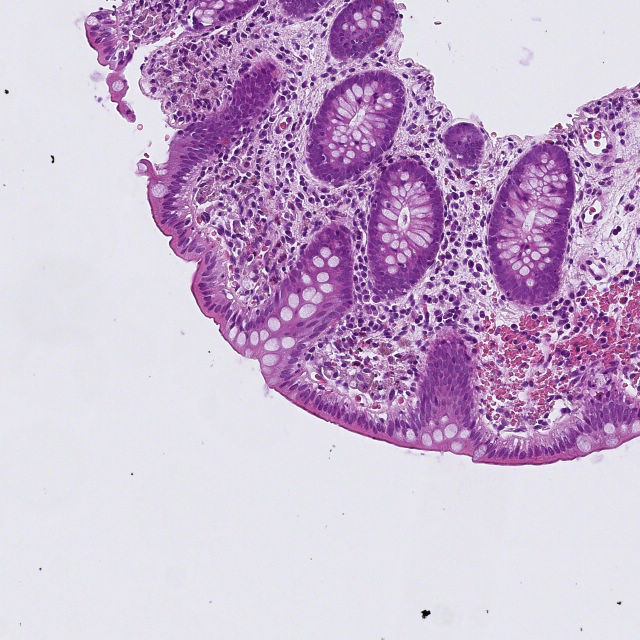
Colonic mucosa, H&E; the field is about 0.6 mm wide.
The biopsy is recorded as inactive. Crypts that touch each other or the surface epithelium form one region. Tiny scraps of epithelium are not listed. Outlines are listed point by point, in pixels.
Epithelium makes up about 40% of the tissue, in 9 regions, 4 cut by the border.
Epithelium:
101,9 86,19 84,24 86,37 96,52 99,63 110,70 107,83 111,100 117,105 120,114 134,121 135,114 124,102 128,84 123,73 132,55 119,41 118,29 112,13 107,9
136,163 135,173 147,177 147,198 155,223 169,238 174,253 196,264 191,288 201,311 234,350 255,351 267,385 303,410 351,432 409,450 450,452 496,466 571,461 639,437 639,398 610,380 592,390 568,418 546,433 504,437 495,433 478,412 476,362 465,342 454,334 432,344 419,387 403,405 370,410 348,395 313,381 304,367 303,354 354,302 354,255 347,228 332,224 319,233 274,294 252,309 232,295 224,252 195,223 192,207 198,172 252,124 274,97 281,74 275,62 264,59 236,83 218,112 180,131 164,162 141,158
192,28 197,33 218,29 244,16 261,0 192,0 189,5
282,8 288,15 301,19 316,13 328,0 282,0
393,74 359,73 325,96 306,146 306,162 316,178 327,184 349,180 391,147 407,103 405,88
392,2 355,0 349,4 331,27 329,48 332,54 342,61 355,60 382,45 391,35 399,15
458,123 448,129 444,136 444,144 456,163 468,167 477,163 482,157 485,141 477,127 471,123
412,160 398,161 382,173 370,205 370,269 376,289 390,301 422,280 444,233 443,193 435,177
553,143 533,147 515,165 489,219 495,280 520,305 547,303 563,280 576,179 569,155